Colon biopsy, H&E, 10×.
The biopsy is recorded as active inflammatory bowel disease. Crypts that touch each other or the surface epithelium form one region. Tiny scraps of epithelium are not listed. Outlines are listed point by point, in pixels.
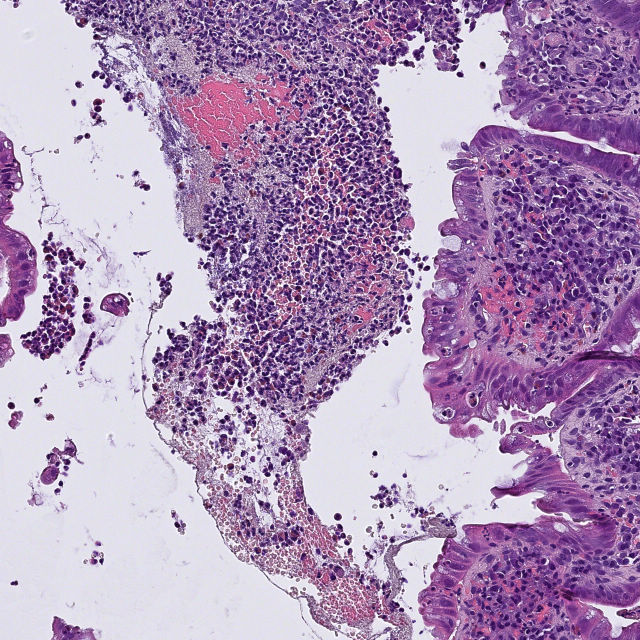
Epithelium:
521,53 510,53 500,66 501,99 511,118 525,121 528,129 484,127 451,163 456,216 445,223 443,234 456,237 459,248 442,249 434,260 434,288 425,293 421,332 423,352 431,358 424,368 425,387 432,401 458,420 481,419 488,407 493,417 501,406 517,406 532,413 529,421 510,427 499,441 499,450 503,454 526,454 527,470 512,492 517,496 541,493 537,505 543,514 533,524 467,525 460,539 445,543 430,584 419,597 420,612 432,639 451,637 459,617 460,584 477,560 495,546 523,540 600,555 614,545 617,534 613,520 562,470 557,457 532,437 556,432 583,404 619,381 639,375 639,344 635,344 639,288 617,311 591,350 548,368 525,366 491,350 472,350 463,320 471,262 485,245 490,226 477,169 479,160 511,145 535,147 603,174 639,195 639,115 589,118 567,113 521,75
588,0 600,17 636,39 635,50 639,59 639,0
0,129 0,285 5,271 8,293 0,306 0,325 20,318 26,308 25,298 37,287 38,256 28,238 6,223 13,214 12,198 23,178 14,147
103,299 100,305 103,311 117,317 123,317 129,313 130,301 124,295 120,293 112,293
52,625 55,639 97,639 91,630 68,625 60,619 56,619
639,580 586,583 568,589 563,596 575,631 583,639 639,639 639,623 615,627 598,608 623,608 637,603
Epithelium makes up about 20% of the tissue, in 6 regions, 5 cut by the border.